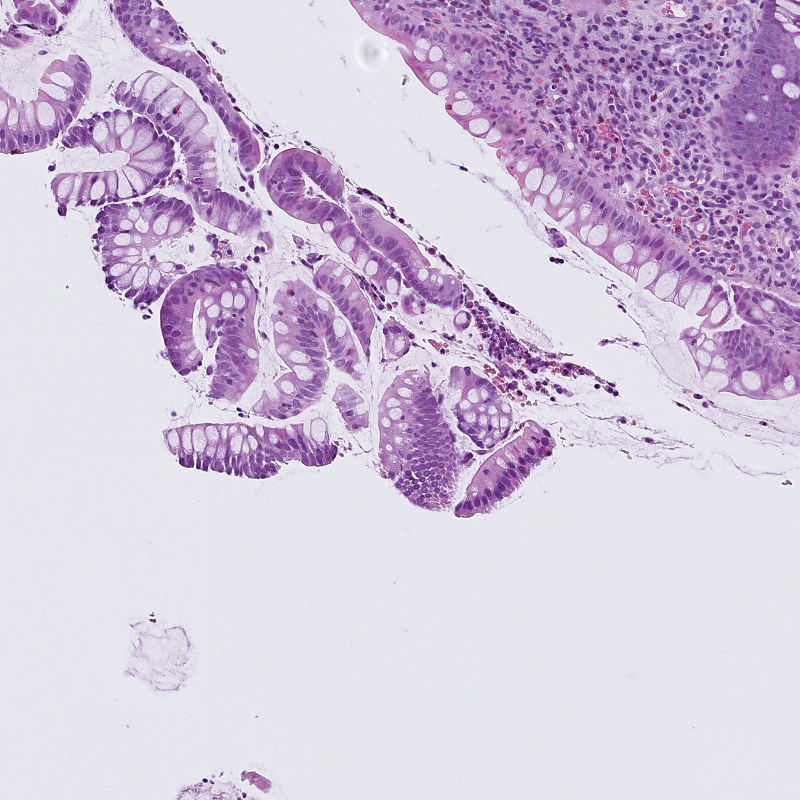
Colon biopsy, H&E, 10×.
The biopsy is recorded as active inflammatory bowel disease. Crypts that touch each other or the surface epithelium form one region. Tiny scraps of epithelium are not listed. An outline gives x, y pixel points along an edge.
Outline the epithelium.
0,86 0,153 35,152 67,132 62,143 68,149 92,147 100,154 123,151 128,155 126,166 142,184 141,188 131,185 128,196 119,193 119,173 110,170 59,174 52,182 62,206 73,201 79,207 100,208 97,238 110,286 139,304 165,297 160,309 165,354 183,376 203,363 193,334 194,310 199,308 197,318 205,322 208,346 216,349 210,395 214,400 237,402 255,380 260,365 254,283 247,275 220,265 199,268 176,281 161,274 153,282 159,265 144,259 144,253 162,241 193,233 195,213 236,236 253,234 263,225 259,209 218,187 214,140 201,137 208,123 205,112 185,91 172,105 173,83 150,98 147,83 137,89 135,81 121,82 114,97 124,110 95,114 70,128 92,82 88,64 78,55 56,60 43,77 63,91 63,98 41,91 29,103 18,102; excluding 176,145 180,147 187,167 188,185 186,190 194,201 193,206 174,197 168,197 162,194 149,195 153,189 164,183 171,173 176,160
0,33 0,45 12,50 18,50 24,45 33,42 33,37 22,32 20,26 17,24 12,24 6,31
19,21 49,38 62,31 59,19 66,17 78,0 49,0 48,4 36,0 13,0
114,0 114,15 132,44 156,64 181,74 195,85 202,101 213,109 237,146 235,154 241,165 252,171 261,160 258,142 222,89 211,79 210,69 191,50 172,47 187,41 177,22 152,0
348,0 369,27 405,48 409,67 431,92 446,94 446,108 463,129 481,139 499,135 492,145 518,183 524,184 531,171 541,173 530,201 540,198 557,222 572,212 565,228 618,270 636,272 648,264 656,267 656,281 672,276 673,295 682,306 685,288 709,291 697,312 703,318 699,329 683,336 700,370 725,375 724,390 740,397 775,401 799,394 798,308 754,287 725,289 686,250 545,144 495,86 503,64 483,36 425,23 392,0
554,0 564,10 577,14 593,14 609,0
799,0 765,1 745,64 720,103 724,146 759,171 780,169 799,147
316,253 303,260 315,287 287,281 273,300 277,307 271,318 274,346 288,370 274,383 275,397 267,392 262,395 257,413 271,421 297,416 321,399 329,377 327,357 340,371 359,380 361,374 354,367 360,360 355,339 365,355 371,352 377,320 362,287 349,269
262,169 259,180 276,205 297,220 318,225 353,264 363,260 363,274 382,291 388,292 394,282 397,295 408,288 432,305 449,308 458,331 470,326 470,303 461,282 432,267 415,242 375,207 353,194 347,198 348,214 307,190 306,177 333,199 343,197 342,175 330,162 307,149 292,148
408,370 379,404 379,473 414,505 435,510 450,504 473,458 458,450 430,375
392,320 382,327 384,347 387,352 399,359 409,352 412,335 400,323
454,367 449,385 460,392 454,406 457,426 477,453 486,457 465,496 455,506 456,516 469,518 487,513 510,497 531,471 552,454 554,442 549,431 535,421 508,442 513,412 505,409 496,387 468,367
165,435 166,446 180,465 252,479 273,475 281,464 292,460 321,467 339,452 339,443 328,433 319,440 301,423 282,427 243,422 188,424
343,384 338,388 334,400 346,427 354,433 359,432 369,425 370,415 367,411 361,413 358,411 358,406 363,403 362,397 348,384
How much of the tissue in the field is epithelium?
About 55%.